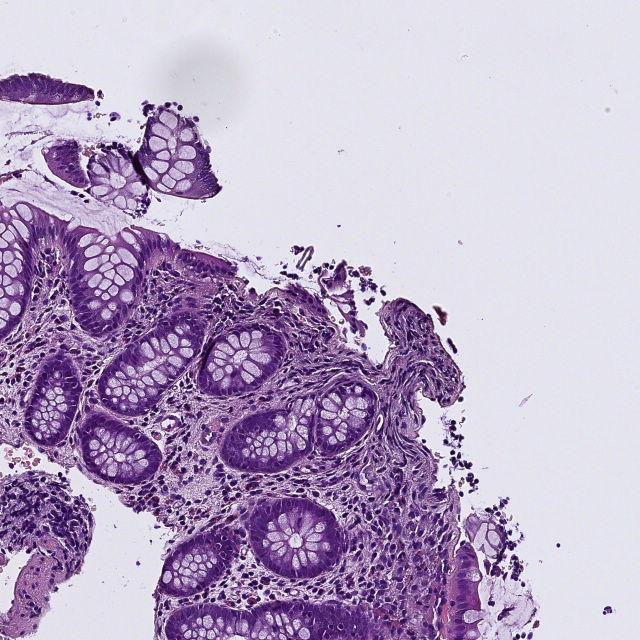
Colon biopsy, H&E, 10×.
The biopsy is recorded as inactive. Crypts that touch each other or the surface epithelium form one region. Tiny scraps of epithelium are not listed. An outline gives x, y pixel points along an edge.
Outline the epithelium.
(0, 81) (0, 100) (10, 103) (55, 107) (94, 97) (93, 90) (40, 73) (14, 75)
(221, 190) (196, 123) (165, 106) (148, 120) (136, 151) (113, 147) (85, 166) (73, 140) (57, 141) (44, 153) (57, 178) (135, 215) (146, 207) (151, 190) (191, 200)
(0, 344) (28, 308) (40, 249) (57, 248) (64, 255) (72, 310) (82, 329) (96, 338) (114, 333) (138, 306) (146, 272) (157, 262) (171, 264) (198, 281) (224, 281) (237, 268) (147, 228) (109, 235) (26, 201) (8, 206) (0, 200)
(62, 355) (44, 363) (24, 411) (24, 432) (43, 448) (54, 447) (65, 438) (81, 399) (76, 368)
(197, 314) (174, 313) (120, 354) (97, 382) (102, 403) (125, 417) (143, 415) (158, 404) (197, 357) (206, 332)
(282, 335) (258, 322) (223, 332) (202, 353) (197, 368) (198, 386) (207, 395) (220, 399) (259, 389) (282, 363) (286, 352)
(377, 396) (362, 380) (342, 376) (240, 421) (227, 434) (220, 455) (233, 469) (272, 474) (314, 452) (340, 454) (372, 426) (378, 413)
(283, 290) (284, 295) (288, 298) (299, 301) (311, 314) (323, 318) (330, 315) (330, 311) (324, 303) (324, 300) (328, 299) (329, 305) (334, 306) (342, 319) (349, 324) (352, 333) (362, 337) (365, 335) (368, 326) (357, 318) (355, 292) (348, 282) (347, 264) (344, 261) (337, 266) (332, 274) (325, 268) (318, 273) (319, 290) (317, 292) (309, 292) (297, 283) (291, 283)
(78, 430) (85, 465) (107, 483) (137, 485) (151, 478) (159, 468) (161, 452) (136, 428) (95, 413)
(249, 517) (249, 538) (255, 555) (281, 577) (304, 580) (325, 574) (343, 553) (344, 541) (335, 517) (309, 499) (265, 500)
(238, 537) (229, 528) (200, 533) (179, 544) (163, 564) (158, 580) (160, 590) (176, 598) (185, 598) (207, 589) (231, 566) (240, 544)
(385, 631) (360, 607) (303, 600) (247, 610) (200, 603) (176, 611) (165, 628) (168, 639) (378, 639)
(475, 513) (471, 513) (465, 520) (463, 527) (466, 538) (460, 544) (454, 559) (448, 639) (479, 639) (480, 624) (484, 618) (478, 595) (482, 574) (476, 552) (480, 550) (485, 554) (483, 565) (488, 572) (491, 561) (503, 556) (508, 543) (506, 530) (492, 519) (480, 519)
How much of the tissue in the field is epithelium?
About 40%.